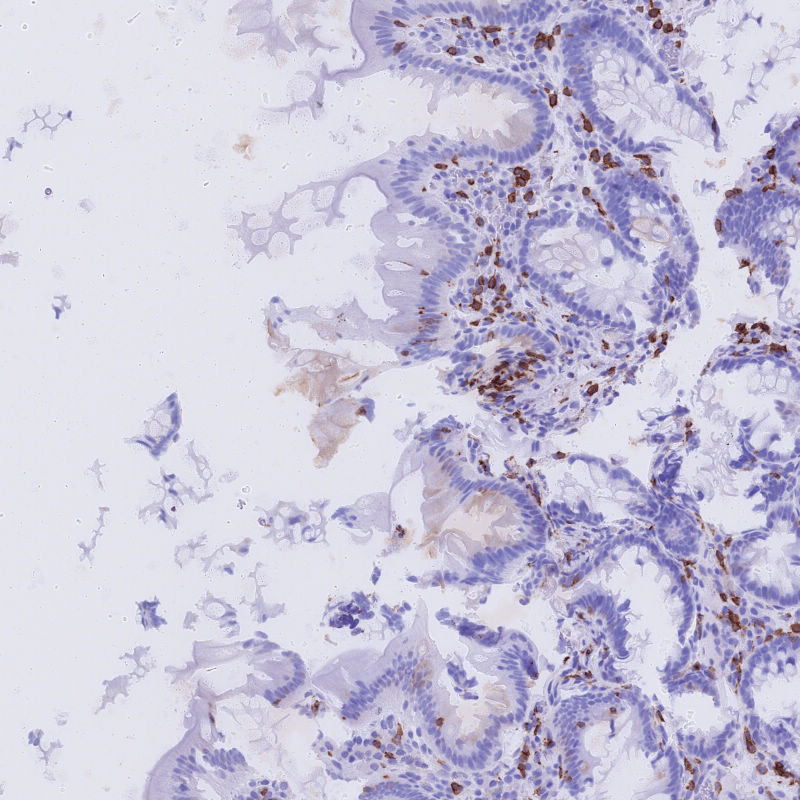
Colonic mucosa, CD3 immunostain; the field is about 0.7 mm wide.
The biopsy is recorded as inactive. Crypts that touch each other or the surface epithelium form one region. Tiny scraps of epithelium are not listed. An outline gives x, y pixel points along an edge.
Epithelium:
352,0 348,26 363,59 340,70 340,77 357,79 387,70 400,80 407,76 413,82 420,78 420,85 431,89 427,107 431,112 442,97 459,97 473,85 493,98 504,95 514,104 525,106 506,119 504,131 476,133 459,126 455,138 449,139 428,127 422,135 408,136 398,145 392,142 387,151 344,175 317,183 319,188 334,188 330,203 316,209 325,215 327,227 335,221 343,222 346,216 340,204 352,181 361,177 373,181 385,198 386,205 369,224 384,244 374,257 373,267 383,283 384,304 396,312 385,319 369,319 373,337 394,351 401,368 446,357 453,366 440,368 437,376 450,390 465,390 470,373 485,360 476,348 492,341 497,347 520,349 535,365 535,380 546,381 555,372 558,348 540,329 506,323 458,337 453,333 449,298 476,260 478,234 436,197 429,187 429,177 440,167 463,162 514,165 531,159 553,136 551,110 541,92 520,77 432,54 412,37 412,31 437,18 462,18 493,30 516,30 545,23 553,10 551,1
565,26 559,52 569,91 589,122 618,150 650,158 674,151 661,135 646,142 635,139 646,119 632,108 617,121 608,114 627,103 679,136 701,144 710,140 715,150 721,149 721,131 708,103 674,80 618,16 586,13
799,117 788,127 775,131 771,150 779,172 799,186
619,169 601,187 607,222 581,210 535,216 519,237 521,274 542,296 627,345 637,334 628,301 646,308 642,317 651,329 676,302 685,305 692,327 699,322 691,284 700,248 676,200 656,180; excluding 629,268 629,274 623,279 623,282 613,288 603,287 602,285 604,282 602,280 600,280 598,285 590,277 591,274 600,268 604,268 605,272 608,274 618,259 624,262
735,188 716,213 715,230 742,255 753,292 760,293 765,278 781,299 791,277 787,249 794,250 799,241 799,193 774,185
263,309 263,323 265,323 267,318 270,318 272,320 270,325 271,328 279,331 280,328 285,324 285,319 292,323 298,321 306,322 311,328 312,324 320,319 319,308 317,306 310,305 299,308 289,308 278,295 272,296 268,302 268,305
798,367 773,351 709,362 689,400 693,407 695,402 703,405 702,418 725,427 719,437 712,432 711,444 702,443 701,430 685,404 666,412 655,407 639,411 647,426 640,442 673,448 655,469 652,484 645,485 620,464 575,453 566,458 568,467 584,463 595,488 566,471 550,506 569,520 597,526 606,516 596,510 601,495 595,493 605,487 611,493 607,500 653,522 665,548 683,557 696,554 701,540 698,522 675,500 696,504 711,498 715,474 733,475 761,461 787,463 799,456; excluding 699,449 702,454 708,456 711,460 710,463 703,466 699,470 700,473 707,474 708,477 702,482 698,481 692,487 684,485 680,480 681,468 684,462 684,457; excluding 704,378 707,375 712,377 719,372 730,374 750,365 753,366 754,369 751,374 753,376 758,375 761,380 761,385 755,391 757,394 771,393 778,396 773,400 774,410 781,419 783,426 765,425 764,423 770,415 768,411 765,411 756,420 755,412 742,418 731,414 718,401 712,401 718,395 717,388 713,383 706,382
175,392 152,409 153,414 144,422 142,434 128,438 128,443 141,445 154,459 159,459 179,438 182,409
383,502 377,494 367,494 359,497 351,505 339,507 332,517 347,528 369,530 379,519 383,511
369,394 362,396 358,400 355,411 357,417 364,417 371,423 375,418 375,401
414,434 401,455 399,479 420,472 423,483 420,512 425,530 421,544 431,559 442,554 444,560 439,568 421,576 411,575 408,581 422,589 456,588 463,592 466,608 476,610 487,602 493,585 506,583 514,572 526,572 520,587 522,605 529,604 540,594 549,597 558,591 573,591 573,597 564,603 566,611 598,619 608,635 613,652 604,665 604,672 616,687 573,695 557,704 550,718 562,762 563,795 553,799 609,798 604,795 607,791 601,789 608,773 603,771 600,779 594,776 593,770 601,766 601,760 586,748 584,736 592,727 605,725 609,729 605,739 610,741 617,738 629,722 630,734 625,737 622,751 627,754 631,748 636,753 641,751 650,759 651,779 634,799 656,795 680,799 683,769 678,756 659,732 646,700 628,684 634,672 622,665 634,660 638,650 646,644 627,629 631,622 631,601 625,598 619,603 620,596 607,590 600,579 602,570 608,579 614,569 620,568 620,558 634,547 634,562 638,566 652,562 657,567 658,580 664,575 668,577 664,599 673,603 677,598 680,603 670,612 676,624 677,641 673,644 674,652 659,670 662,685 672,699 695,692 709,696 727,718 721,728 712,727 704,732 689,728 690,724 682,716 666,710 666,720 678,745 692,756 709,760 723,753 742,727 746,742 764,750 773,748 782,754 798,753 799,711 796,705 786,708 788,715 775,714 766,721 757,711 754,693 761,689 769,675 786,679 797,675 799,634 781,632 757,649 748,660 737,687 741,706 734,708 726,704 715,677 689,666 696,651 689,634 695,614 692,590 678,563 655,542 636,533 620,534 575,566 568,566 548,548 548,523 530,494 510,481 480,476 472,467 465,450 467,431 456,416 450,414
799,479 796,503 773,508 763,524 732,543 729,571 741,588 783,607 799,605; excluding 792,534 794,536 794,540 791,542 788,542 782,546 781,549 783,554 774,561 774,563 780,574 773,577 770,575 770,579 768,581 764,582 758,574 759,570 757,568 755,569 754,572 752,571 752,567 755,565 760,566 762,563 771,562 771,560 768,556 768,551 770,549 767,546 761,547 760,542 761,541 766,541 773,533 776,533 778,535 780,535 782,532 785,532 787,534
156,598 153,600 141,601 138,605 140,622 146,630 152,628 158,630 162,625 167,624 166,619 157,613 159,600
535,645 519,630 492,628 468,613 451,614 446,606 434,617 457,632 468,652 444,658 429,635 422,602 409,626 403,619 412,609 407,601 377,607 359,590 325,608 328,626 347,628 353,637 378,634 384,640 386,630 392,637 381,652 354,648 314,675 297,652 266,637 228,644 197,640 188,673 240,658 253,671 243,685 222,693 203,685 196,689 183,719 185,732 147,775 141,799 207,799 205,790 197,787 200,780 220,799 247,799 242,785 254,769 236,747 215,746 226,738 216,726 217,711 234,719 238,714 251,716 261,732 258,737 252,733 251,744 261,754 273,751 277,766 283,767 287,751 269,709 290,706 311,686 338,700 340,720 353,729 386,709 404,712 445,761 478,772 502,750 504,735 517,729 531,709 531,689 539,675; excluding 441,672 443,670 446,671 446,674 451,679 452,682 451,684 453,686 455,692 463,700 465,701 477,701 481,702 483,704 483,710 480,711 477,708 471,709 468,705 464,707 460,707 456,703 452,704 450,701 450,693 447,690 446,686 444,684 438,682 438,680 441,675
208,593 202,600 199,608 207,617 218,621 220,628 230,629 224,636 226,638 238,635 240,625 236,618 237,610 223,598 218,598
298,784 298,791 305,795 305,797 301,799 327,799 327,794 315,775 305,781 301,781
357,799 440,799 434,795 429,795 424,793 409,783 394,778 386,778 376,782 366,784 362,788 362,790
Epithelium makes up about 55% of the tissue, in 17 regions, 9 cut by the border.